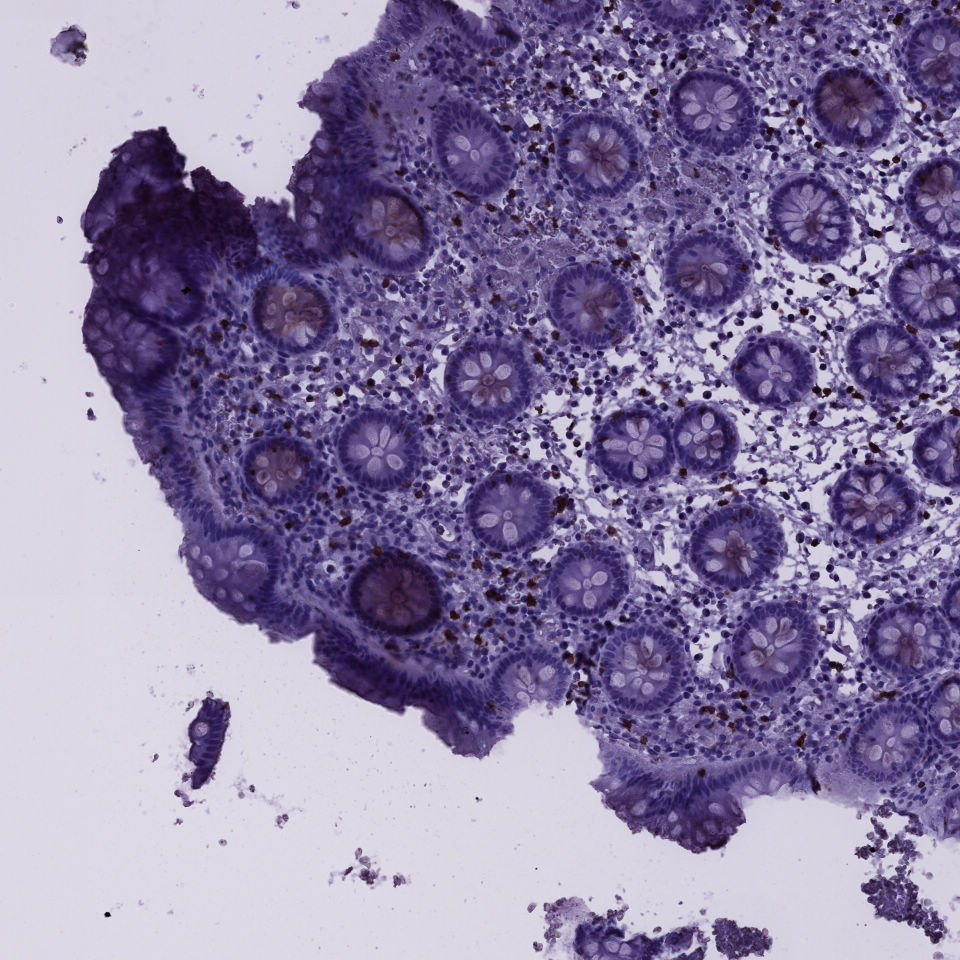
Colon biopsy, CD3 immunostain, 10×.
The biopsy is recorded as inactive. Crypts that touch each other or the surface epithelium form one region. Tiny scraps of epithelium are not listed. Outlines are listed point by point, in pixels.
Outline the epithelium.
(391, 0) (375, 39) (338, 58) (298, 103) (321, 123) (288, 186) (294, 218) (286, 201) (258, 199) (246, 206) (230, 184) (202, 167) (190, 175) (193, 186) (185, 187) (184, 158) (162, 125) (116, 148) (98, 175) (83, 224) (94, 245) (86, 260) (95, 281) (83, 340) (139, 458) (182, 523) (183, 553) (200, 593) (240, 624) (256, 624) (272, 645) (311, 636) (312, 663) (334, 683) (397, 712) (422, 708) (429, 728) (456, 754) (482, 757) (530, 706) (562, 703) (569, 681) (564, 663) (539, 645) (506, 656) (488, 678) (474, 680) (385, 656) (330, 611) (282, 591) (283, 547) (267, 530) (225, 518) (182, 427) (177, 372) (185, 335) (202, 316) (215, 283) (235, 289) (260, 340) (281, 353) (307, 355) (332, 340) (338, 318) (303, 270) (358, 261) (415, 272) (434, 252) (418, 202) (384, 176) (391, 161) (382, 117) (385, 85) (404, 54) (437, 24) (449, 23) (467, 42) (496, 54) (518, 44) (514, 0) (492, 0) (484, 16) (450, 0)
(443, 99) (431, 114) (435, 156) (443, 173) (471, 198) (500, 198) (516, 172) (515, 156) (506, 137) (471, 102)
(524, 0) (545, 19) (559, 26) (571, 27) (592, 21) (602, 0)
(575, 116) (557, 135) (561, 170) (590, 197) (616, 199) (627, 193) (641, 177) (641, 145) (633, 130) (607, 115)
(637, 0) (648, 18) (663, 30) (698, 31) (714, 12) (714, 0)
(679, 80) (671, 90) (674, 122) (685, 140) (718, 154) (748, 144) (757, 117) (752, 95) (741, 81) (706, 70)
(829, 70) (815, 82) (811, 97) (812, 110) (823, 131) (845, 148) (872, 149) (885, 141) (894, 117) (887, 89) (855, 67)
(920, 23) (907, 41) (906, 75) (917, 92) (933, 104) (957, 105) (959, 22) (937, 18)
(677, 241) (664, 266) (666, 286) (676, 296) (703, 309) (729, 307) (743, 296) (751, 282) (751, 263) (736, 243) (711, 232)
(793, 178) (773, 193) (768, 205) (774, 233) (790, 254) (807, 263) (837, 260) (852, 235) (847, 203) (825, 180) (808, 175)
(908, 255) (889, 281) (895, 308) (916, 329) (932, 333) (953, 329) (959, 323) (959, 268) (949, 259) (928, 253)
(936, 158) (921, 165) (908, 179) (907, 212) (912, 223) (930, 238) (959, 248) (959, 162)
(468, 341) (447, 363) (444, 384) (449, 396) (479, 422) (496, 424) (516, 416) (531, 401) (536, 386) (530, 362) (522, 351) (502, 341)
(561, 271) (548, 296) (557, 327) (567, 338) (588, 348) (620, 343) (635, 326) (635, 306) (621, 280) (595, 263)
(751, 345) (732, 368) (741, 394) (763, 408) (792, 408) (800, 403) (815, 381) (815, 367) (808, 353) (782, 338)
(859, 329) (846, 350) (847, 369) (854, 380) (872, 394) (911, 399) (931, 375) (928, 350) (915, 335) (885, 322)
(261, 440) (243, 460) (245, 482) (253, 495) (269, 506) (292, 506) (312, 497) (322, 476) (313, 452) (293, 438)
(366, 410) (347, 423) (337, 440) (342, 468) (363, 488) (380, 492) (404, 489) (422, 463) (423, 436) (415, 424) (399, 414)
(494, 474) (469, 497) (466, 512) (473, 534) (500, 552) (539, 544) (555, 518) (551, 490) (525, 473)
(739, 437) (724, 413) (704, 403) (672, 422) (649, 410) (627, 408) (602, 425) (595, 452) (613, 480) (642, 487) (658, 482) (675, 465) (696, 474) (724, 470) (736, 457)
(731, 505) (711, 513) (691, 539) (690, 565) (707, 582) (745, 589) (762, 582) (778, 566) (785, 535) (767, 508)
(839, 479) (831, 512) (838, 528) (850, 536) (883, 543) (905, 536) (917, 524) (919, 496) (902, 476) (884, 467) (856, 466)
(958, 415) (946, 416) (933, 423) (918, 436) (914, 447) (917, 463) (925, 477) (945, 487) (959, 487)
(369, 556) (354, 571) (348, 587) (348, 601) (359, 623) (389, 635) (414, 635) (434, 623) (443, 607) (431, 569) (401, 551)
(580, 543) (553, 564) (546, 574) (546, 590) (553, 608) (566, 615) (600, 616) (615, 609) (630, 591) (631, 570) (613, 547)
(658, 624) (623, 628) (606, 645) (600, 663) (611, 701) (637, 715) (658, 713) (668, 706) (684, 676) (681, 640)
(794, 602) (756, 607) (732, 639) (737, 680) (755, 694) (786, 691) (809, 670) (816, 655) (818, 628)
(919, 603) (892, 607) (880, 613) (872, 621) (867, 635) (867, 648) (874, 662) (903, 678) (919, 678) (943, 663) (950, 649) (949, 632) (936, 610)
(958, 581) (949, 591) (946, 591) (943, 594) (942, 607) (949, 622) (959, 633) (959, 581)
(215, 700) (208, 700) (203, 704) (188, 728) (188, 758) (193, 766) (193, 780) (197, 784) (207, 781) (215, 768) (228, 725) (225, 706)
(959, 674) (946, 677) (927, 696) (927, 721) (903, 703) (872, 711) (853, 732) (842, 760) (819, 773) (775, 755) (654, 768) (603, 734) (597, 739) (602, 763) (597, 786) (613, 810) (648, 824) (656, 836) (688, 849) (721, 845) (743, 820) (747, 799) (776, 796) (784, 788) (792, 795) (854, 800) (912, 778) (929, 729) (941, 742) (959, 744)
(959, 789) (932, 805) (925, 813) (929, 831) (940, 841) (959, 843)
(576, 931) (574, 949) (580, 959) (654, 959) (657, 954) (654, 939) (628, 937) (614, 926) (588, 922)
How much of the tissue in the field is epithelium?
About 45%.